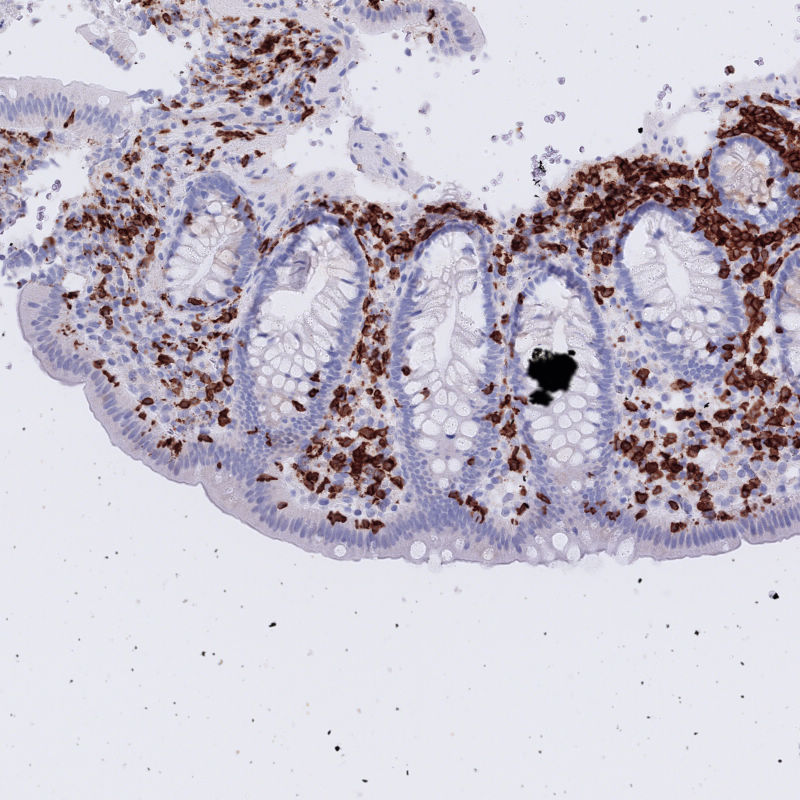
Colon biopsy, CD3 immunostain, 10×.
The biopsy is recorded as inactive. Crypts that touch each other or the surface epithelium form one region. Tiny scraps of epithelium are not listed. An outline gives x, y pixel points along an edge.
Epithelium:
(0, 76) (0, 125) (8, 128) (58, 129) (77, 141) (93, 144) (116, 138) (128, 128) (176, 118) (174, 113) (156, 105) (141, 107) (135, 113) (125, 91) (73, 80) (65, 85) (59, 79) (41, 76)
(86, 0) (84, 7) (90, 10) (95, 19) (90, 23) (79, 25) (76, 32) (91, 47) (106, 54) (117, 67) (128, 71) (136, 63) (133, 58) (137, 51) (128, 33) (130, 30) (140, 36) (147, 33) (149, 25) (146, 13) (141, 11) (127, 15) (122, 7) (115, 7) (112, 4) (109, 7) (109, 13) (105, 14) (100, 8) (103, 4) (102, 0)
(329, 4) (338, 18) (368, 34) (410, 26) (442, 25) (457, 52) (472, 57) (486, 43) (477, 19) (459, 1) (336, 0)
(16, 294) (17, 324) (41, 371) (82, 386) (112, 445) (170, 481) (201, 485) (223, 513) (309, 553) (423, 564) (449, 552) (450, 564) (535, 567) (566, 564) (572, 549) (581, 560) (602, 552) (617, 558) (630, 545) (631, 561) (662, 562) (799, 535) (799, 495) (721, 518) (713, 511) (700, 522) (668, 521) (615, 501) (623, 416) (611, 329) (589, 283) (554, 262) (522, 286) (510, 313) (506, 376) (530, 474) (524, 515) (506, 522) (471, 495) (501, 432) (502, 336) (488, 238) (468, 222) (426, 235) (389, 328) (386, 386) (407, 488) (401, 511) (385, 522) (349, 524) (299, 507) (285, 482) (285, 463) (313, 452) (368, 304) (370, 268) (343, 218) (306, 210) (262, 270) (234, 344) (236, 401) (214, 433) (171, 434) (71, 340) (63, 291) (32, 282); excluding (480, 285) (482, 287) (481, 297) (483, 301) (481, 307) (486, 324) (475, 331) (471, 331) (468, 326) (470, 319) (458, 312) (455, 316) (456, 319) (449, 347) (451, 357) (440, 367) (435, 364) (430, 371) (422, 368) (412, 369) (410, 366) (409, 352) (414, 343) (421, 338) (432, 338) (434, 331) (446, 319) (447, 310) (451, 307) (452, 302) (455, 301) (459, 303) (462, 298) (470, 296); excluding (550, 277) (563, 281) (566, 288) (571, 292) (571, 295) (567, 298) (568, 305) (563, 311) (546, 302) (541, 303) (536, 294) (536, 288) (545, 283); excluding (325, 263) (323, 267) (327, 278) (322, 289) (312, 299) (322, 307) (327, 308) (330, 302) (338, 309) (339, 315) (336, 318) (337, 324) (335, 326) (326, 323) (318, 311) (312, 307) (307, 315) (304, 314) (300, 320) (295, 320) (291, 326) (286, 324) (282, 317) (277, 317) (269, 312) (262, 312) (262, 307) (267, 303) (269, 305) (271, 303) (270, 295) (279, 290) (303, 293) (316, 272) (316, 268) (321, 262); excluding (440, 241) (443, 246) (450, 249) (452, 264) (449, 268) (445, 267) (439, 277) (428, 277) (425, 272) (424, 263) (430, 261) (431, 255) (429, 249) (431, 245)
(222, 171) (204, 174) (190, 186) (160, 272) (172, 305) (188, 312) (209, 311) (236, 298) (258, 262) (257, 214)
(646, 201) (616, 234) (615, 283) (675, 379) (709, 386) (723, 378) (746, 333) (735, 272) (723, 247) (684, 209); excluding (640, 220) (651, 217) (658, 223) (655, 231) (649, 227) (646, 230) (650, 241) (648, 245) (657, 250) (659, 244) (664, 242) (672, 248) (672, 253) (688, 273) (691, 285) (690, 292) (684, 297) (683, 304) (680, 306) (666, 281) (667, 269) (664, 257) (660, 253) (651, 257) (646, 263) (635, 266) (631, 270) (623, 263) (623, 251) (626, 240)
(720, 141) (708, 167) (711, 196) (719, 210) (746, 228) (785, 225) (799, 204) (799, 179) (791, 166) (756, 135) (737, 134)
(799, 249) (785, 258) (771, 299) (772, 332) (780, 372) (799, 394) (799, 326) (791, 329) (784, 321) (787, 315) (799, 315)
Epithelium makes up about 45% of the tissue, in 8 regions, 6 cut by the border.